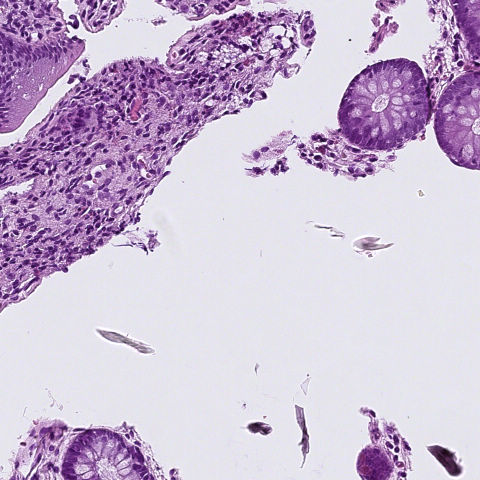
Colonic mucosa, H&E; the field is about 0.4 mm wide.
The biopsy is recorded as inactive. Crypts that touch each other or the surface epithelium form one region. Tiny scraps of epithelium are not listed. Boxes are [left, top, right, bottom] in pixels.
Epithelium makes up about 20% of the tissue, in 5 regions, 5 cut by the border.
Epithelium:
[0, 29, 85, 134]
[338, 58, 479, 171]
[449, 0, 479, 57]
[62, 428, 155, 479]
[357, 447, 392, 479]